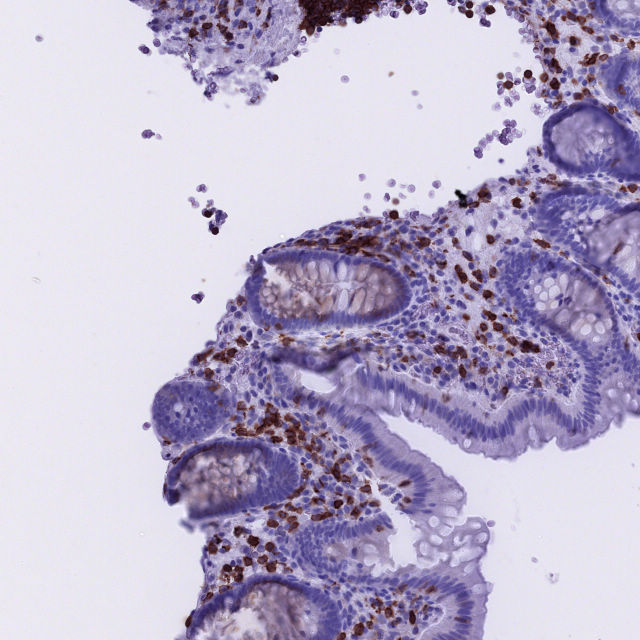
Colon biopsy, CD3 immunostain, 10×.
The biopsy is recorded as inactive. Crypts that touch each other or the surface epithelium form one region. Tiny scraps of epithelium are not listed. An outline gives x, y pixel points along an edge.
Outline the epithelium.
(545, 123) (545, 154) (562, 171) (574, 176) (604, 173) (639, 182) (639, 137) (608, 107) (596, 101) (576, 102)
(589, 0) (595, 15) (607, 25) (639, 32) (639, 0)
(616, 56) (601, 70) (604, 87) (610, 97) (639, 115) (639, 56)
(245, 284) (254, 321) (276, 332) (371, 325) (411, 300) (407, 279) (385, 262) (319, 250) (265, 253)
(543, 252) (511, 254) (498, 285) (530, 320) (578, 355) (581, 380) (571, 404) (528, 396) (487, 411) (386, 371) (355, 350) (307, 340) (278, 347) (269, 359) (283, 398) (329, 420) (382, 479) (400, 487) (402, 510) (417, 533) (415, 560) (397, 563) (390, 551) (397, 528) (387, 514) (357, 523) (310, 521) (294, 533) (292, 554) (314, 570) (356, 583) (432, 596) (445, 617) (421, 639) (483, 639) (490, 587) (482, 565) (490, 531) (479, 517) (460, 523) (464, 488) (392, 431) (383, 416) (419, 423) (469, 454) (505, 460) (551, 441) (575, 450) (612, 424) (639, 416) (639, 353) (610, 294) (578, 267)
(547, 193) (537, 205) (543, 233) (592, 270) (617, 279) (639, 302) (639, 203) (622, 203) (582, 186)
(223, 388) (212, 383) (168, 383) (156, 394) (152, 405) (155, 430) (176, 444) (190, 444) (211, 435) (232, 412) (232, 399)
(161, 492) (168, 506) (183, 504) (189, 516) (203, 520) (297, 499) (301, 475) (290, 455) (262, 442) (216, 440) (185, 453)
(342, 616) (321, 589) (258, 574) (195, 611) (176, 639) (337, 639)
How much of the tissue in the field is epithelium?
About 45%.